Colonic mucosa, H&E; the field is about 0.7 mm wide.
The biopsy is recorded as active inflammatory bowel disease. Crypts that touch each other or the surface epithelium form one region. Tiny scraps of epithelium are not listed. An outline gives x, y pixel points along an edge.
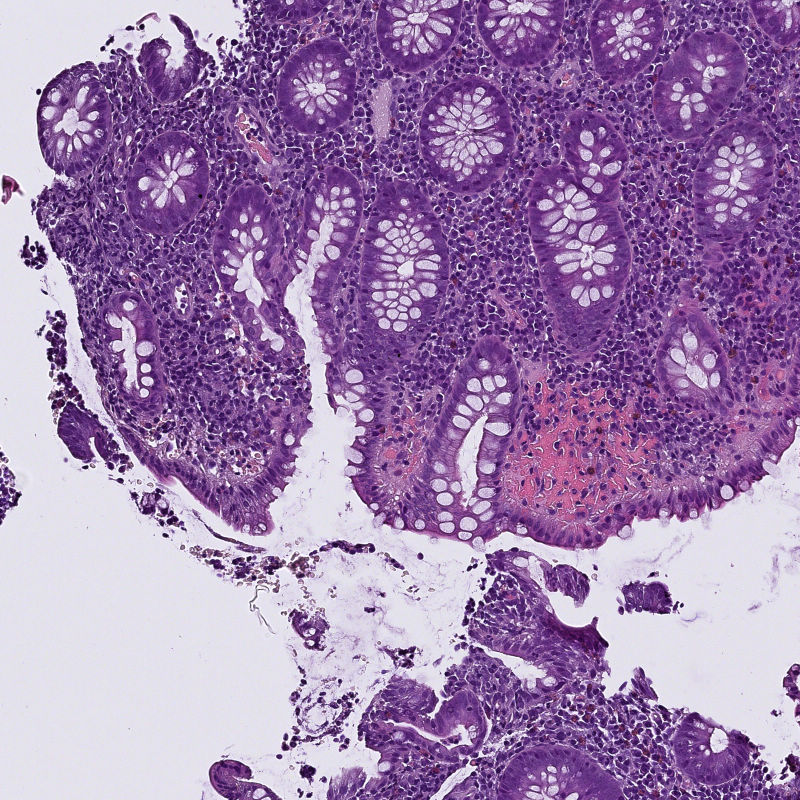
Epithelium:
88,64 55,77 43,91 36,113 37,137 46,163 71,178 93,169 112,131 109,101
178,18 173,22 184,36 185,49 180,65 170,64 172,48 161,37 147,43 140,55 146,82 157,98 167,103 174,102 191,90 205,64 205,56 196,45 193,34
263,5 269,17 284,22 297,22 319,13 330,0 263,0
319,40 300,50 285,66 278,84 278,105 283,115 308,134 343,123 356,101 357,72 352,58 341,44
382,1 376,25 378,42 386,58 402,70 430,66 454,42 464,0
481,78 460,80 441,90 419,124 421,153 429,173 461,194 494,182 515,146 507,102
480,0 477,27 497,59 522,67 550,53 562,29 565,0
590,112 569,118 562,136 565,163 536,177 529,203 556,330 582,355 608,328 632,259 618,210 629,155 610,123
657,0 603,0 589,26 593,60 601,76 611,82 624,82 651,62 665,31 664,15
721,33 694,35 658,77 653,94 654,113 660,125 676,139 689,140 701,135 714,124 742,85 746,67 743,53 734,41
756,122 736,121 721,129 697,170 693,185 695,225 701,237 713,245 732,244 763,215 776,154 770,137
748,0 757,22 766,33 784,45 799,39 799,0
187,135 172,132 156,139 138,157 127,181 129,211 149,232 176,230 204,201 210,181 207,157
220,218 214,245 217,275 246,337 262,358 272,362 292,360 303,347 285,297 308,263 323,225 331,227 310,289 328,360 327,388 331,398 349,403 355,425 362,430 351,445 351,484 370,512 397,531 470,545 507,532 568,551 593,550 618,537 634,520 675,517 683,522 722,508 768,475 798,434 799,343 786,374 780,410 733,465 680,486 626,497 594,523 554,519 518,504 506,493 504,468 522,388 510,351 487,338 459,371 417,469 391,482 381,472 387,429 388,375 395,362 423,339 450,280 450,254 428,199 403,181 379,193 364,239 358,335 347,341 336,323 335,294 363,220 363,193 352,175 330,168 314,180 305,198 301,230 287,250 279,216 255,186 240,189; excluding 485,416 486,420 482,427 482,436 474,461 477,480 472,488 471,496 465,498 459,465 460,450 471,429 481,417; excluding 248,254 251,255 250,259 253,275 259,282 263,291 263,296 258,306 248,298 245,290 236,289 236,283 239,279 239,270 243,266 244,259
126,292 101,310 98,327 115,364 121,396 148,418 160,412 165,400 160,344 151,309 140,295; excluding 112,318 116,318 120,321 126,319 134,329 135,341 133,344 133,353 136,359 136,378 129,386 126,385 128,370 124,367 124,351 114,349 114,343 123,340 123,329 121,327 113,325 111,323
682,308 668,322 656,355 660,384 690,411 728,416 740,396 717,334 699,312
71,404 58,422 58,434 71,454 87,462 97,454 106,453 112,444 106,428 90,412
311,424 300,411 286,417 271,456 260,472 237,480 206,474 171,457 170,445 154,445 152,440 141,439 127,428 122,435 127,447 161,483 168,486 178,481 203,506 237,531 263,536 273,526 270,505 284,492 296,473 301,439
294,609 289,615 291,625 304,641 304,646 315,652 322,651 324,648 321,642 330,627 328,623 320,617 311,619 307,613
512,548 498,551 493,562 499,571 514,576 531,615 524,619 522,627 489,641 494,649 532,663 543,673 531,687 521,687 516,692 516,706 527,709 556,696 576,668 589,657 601,659 608,644 591,627 564,625 556,617 547,595 531,576 529,565 520,564 530,558 530,553
542,560 540,566 546,588 550,592 561,592 578,606 583,604 590,592 589,578 571,565 565,563 553,566
622,590 625,606 629,610 660,615 668,614 671,611 673,603 670,593 660,582 650,584 638,581 631,582
212,767 211,782 226,799 282,799 267,786 250,782 250,772 240,762 223,760
480,702 473,694 463,692 436,712 437,699 430,689 410,678 394,677 375,697 359,725 367,747 379,754 377,773 369,777 360,768 346,772 330,787 327,799 354,798 390,784 413,745 451,763 468,757 482,746 488,731
497,790 497,799 624,799 618,783 585,755 553,746 520,754
690,714 674,739 676,762 681,771 691,779 709,785 739,774 750,758 748,738 738,731 730,731 726,735 726,745 714,750 711,738 717,729 716,724 698,713
795,662 788,669 787,674 783,679 782,683 786,690 786,695 796,704 794,709 794,716 797,719 797,723 799,726 799,688 797,684 799,676 799,663
Epithelium makes up about 40% of the tissue, in 27 regions, 10 cut by the border.